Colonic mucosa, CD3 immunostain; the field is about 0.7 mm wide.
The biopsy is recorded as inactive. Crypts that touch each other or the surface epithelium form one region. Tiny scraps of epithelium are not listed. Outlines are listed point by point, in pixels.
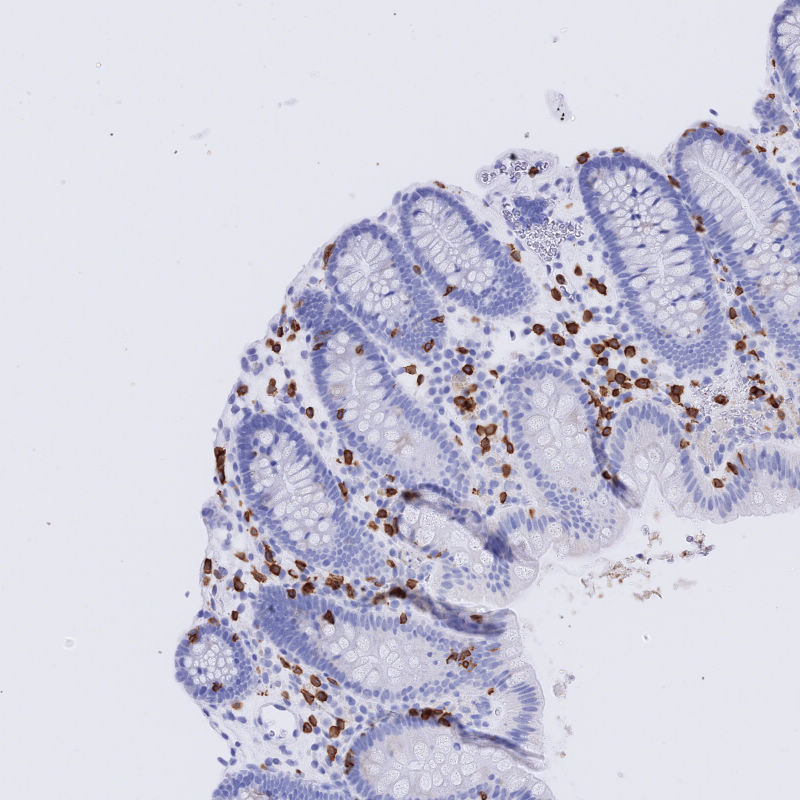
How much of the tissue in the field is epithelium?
About 65%.
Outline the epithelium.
583,161 579,190 619,306 675,377 719,377 732,350 698,228 749,298 746,321 799,364 799,205 745,135 688,130 672,176 624,153; excluding 704,167 712,167 714,162 717,160 720,164 721,170 729,177 731,183 761,210 764,215 762,219 764,231 760,235 758,235 753,228 748,227 748,216 740,205 717,203 717,201 724,196 725,191 721,189 719,184 703,170
786,0 772,18 770,51 786,95 799,112 799,0
799,453 746,447 724,477 708,481 663,407 643,400 613,421 573,371 525,361 505,377 508,449 537,505 490,521 470,498 461,442 404,388 376,341 424,363 447,344 441,298 480,318 513,319 532,310 533,280 518,252 460,197 435,186 403,199 402,242 373,222 348,227 324,255 330,291 306,288 293,309 310,335 316,395 339,439 401,489 386,526 438,563 434,597 446,617 428,623 410,611 354,610 269,584 251,602 253,624 274,647 366,701 478,695 459,713 388,712 364,731 343,761 353,795 257,769 228,775 211,799 556,799 531,773 544,770 545,701 506,606 535,581 541,556 550,547 565,558 611,547 642,508 652,476 678,517 726,523 799,506
243,420 236,455 253,517 309,564 382,581 391,572 382,544 350,513 341,481 313,445 273,415
212,619 192,629 178,645 175,676 190,695 213,708 236,705 255,690 255,670 231,629